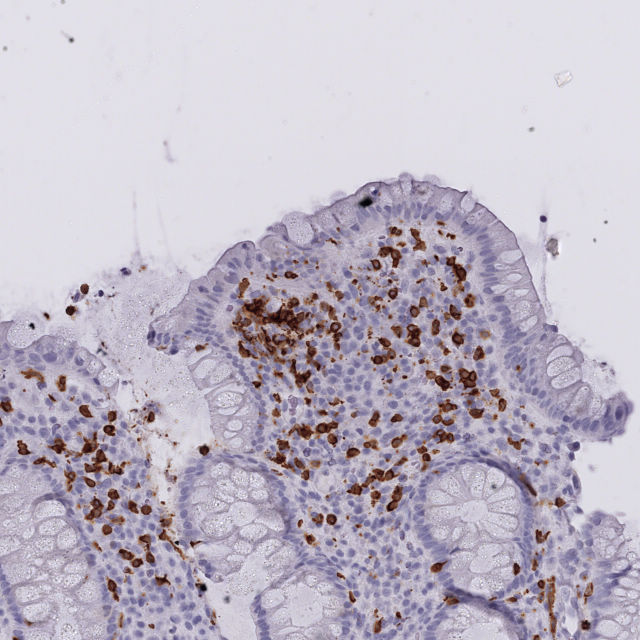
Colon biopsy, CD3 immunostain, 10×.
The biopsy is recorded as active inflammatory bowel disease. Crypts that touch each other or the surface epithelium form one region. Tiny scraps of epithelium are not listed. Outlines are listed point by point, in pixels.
Epithelium:
(467, 190) (404, 171) (311, 212) (293, 211) (261, 238) (230, 246) (176, 306) (131, 309) (113, 343) (95, 350) (61, 331) (25, 342) (22, 322) (0, 313) (0, 369) (15, 378) (68, 375) (110, 400) (150, 360) (142, 393) (155, 419) (177, 425) (176, 414) (201, 407) (213, 439) (186, 460) (173, 497) (180, 541) (216, 586) (247, 584) (257, 639) (353, 639) (357, 611) (343, 574) (311, 550) (287, 484) (262, 460) (269, 403) (222, 317) (246, 279) (317, 290) (338, 273) (340, 255) (395, 225) (451, 232) (476, 261) (510, 389) (542, 417) (602, 444) (624, 436) (636, 410) (622, 392) (595, 390) (586, 355) (549, 319) (518, 235)
(14, 450) (0, 466) (0, 593) (11, 639) (119, 639) (119, 592) (50, 461)
(440, 464) (412, 501) (413, 532) (440, 595) (422, 639) (538, 639) (515, 606) (537, 568) (541, 507) (529, 478) (480, 453)
(598, 509) (580, 532) (582, 552) (594, 566) (583, 639) (639, 639) (639, 551) (630, 547) (625, 523)
Epithelium makes up about 45% of the tissue, in 4 regions, 4 cut by the border.